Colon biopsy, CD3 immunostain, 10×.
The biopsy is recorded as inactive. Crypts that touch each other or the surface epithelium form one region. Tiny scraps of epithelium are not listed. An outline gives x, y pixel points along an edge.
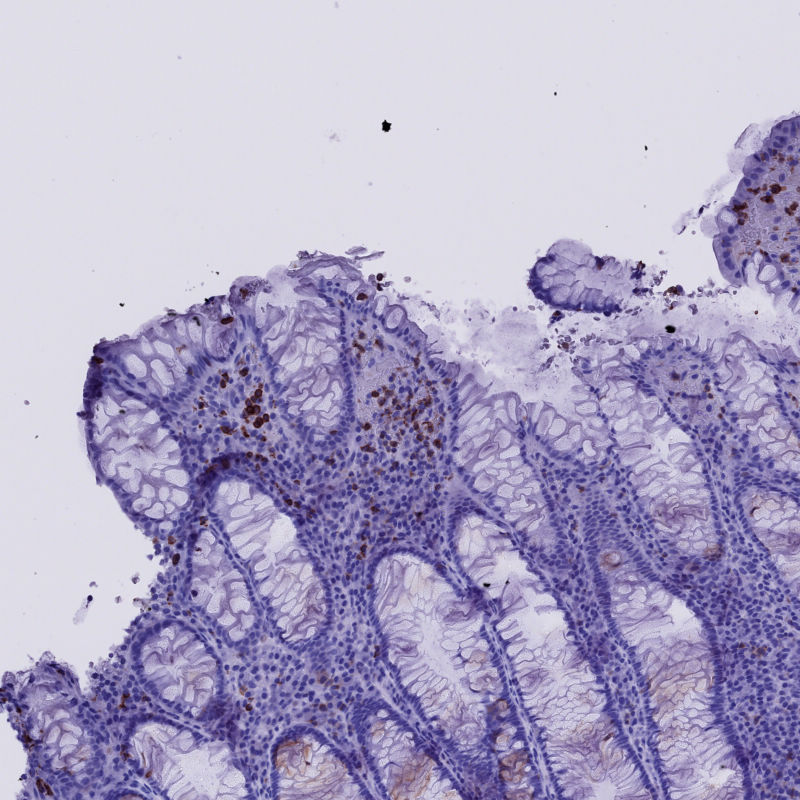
Epithelium:
799,114 775,124 765,137 752,140 752,151 744,160 732,197 701,225 711,237 725,280 736,287 760,288 776,308 798,321 799,286 757,245 757,195 776,162 799,142
101,345 82,414 93,469 148,537 186,541 181,599 240,653 270,630 291,652 320,649 336,623 333,587 302,519 262,482 224,466 199,499 177,413 238,351 242,323 287,426 320,451 344,446 355,431 348,312 426,364 448,396 448,460 491,510 465,497 450,509 446,542 466,589 440,560 397,544 368,564 367,613 398,689 489,799 545,799 512,685 558,799 658,799 601,662 545,575 565,573 573,549 533,454 591,473 614,464 658,545 694,572 718,572 727,533 710,465 656,381 678,358 707,368 738,435 730,477 741,526 799,614 799,495 778,486 799,486 799,425 783,393 799,379 799,337 793,346 759,346 741,329 680,328 672,337 653,333 648,316 630,318 618,338 577,358 569,394 555,405 496,389 437,328 422,328 350,261 324,255 280,279 248,282 229,299 232,315 176,314
531,269 533,293 552,308 604,316 624,311 620,288 595,256 575,242 554,245
584,487 579,516 608,632 633,667 665,799 754,799 749,760 726,710 726,664 712,620 656,570 605,495
152,624 139,633 130,653 145,690 184,718 211,725 230,712 233,696 223,663 208,640 176,618
27,675 17,706 26,739 53,783 70,790 88,789 103,774 106,762 102,732 61,680
125,727 121,757 163,799 258,799 231,736 203,734 160,713 138,713
274,743 272,799 375,799 351,760 324,733 297,725
355,701 352,727 384,799 473,799 438,752 383,699
Epithelium makes up about 65% of the tissue, in 9 regions, 6 cut by the border.